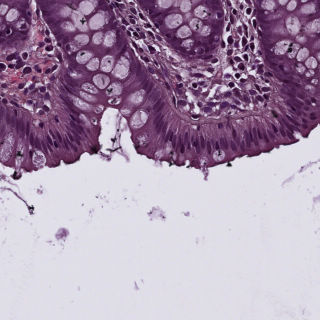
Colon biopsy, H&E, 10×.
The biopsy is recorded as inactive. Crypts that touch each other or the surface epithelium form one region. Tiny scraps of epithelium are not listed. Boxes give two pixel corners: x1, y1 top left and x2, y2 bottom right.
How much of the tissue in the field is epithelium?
About 65%.
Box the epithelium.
x1=0 y1=0 x2=319 y2=173
x1=0 y1=0 x2=33 y2=51
x1=135 y1=0 x2=226 y2=62